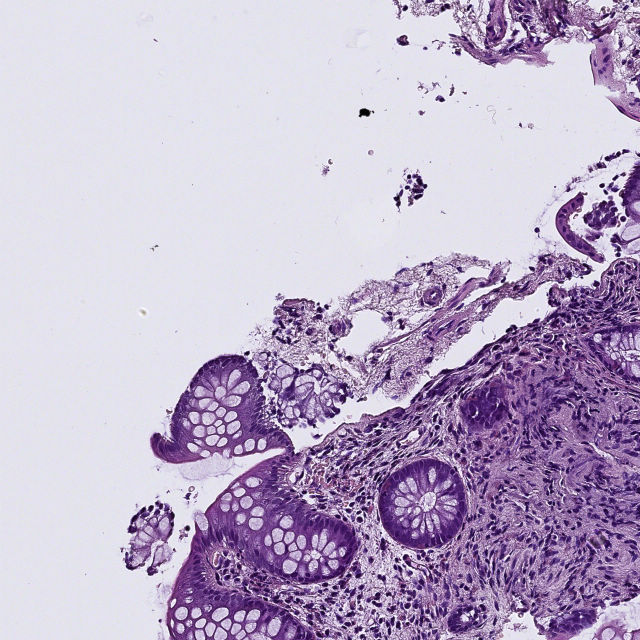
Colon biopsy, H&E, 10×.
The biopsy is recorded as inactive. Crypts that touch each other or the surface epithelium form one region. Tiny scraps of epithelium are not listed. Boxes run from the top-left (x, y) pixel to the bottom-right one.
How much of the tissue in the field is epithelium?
About 25%.
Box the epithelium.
(555, 195) to (621, 263)
(622, 164) to (639, 226)
(150, 355) to (359, 639)
(281, 364) to (348, 422)
(460, 380) to (510, 433)
(584, 322) to (639, 385)
(120, 500) to (175, 571)
(378, 458) to (469, 550)
(447, 602) to (489, 635)
(545, 608) to (599, 639)
(592, 619) to (639, 639)